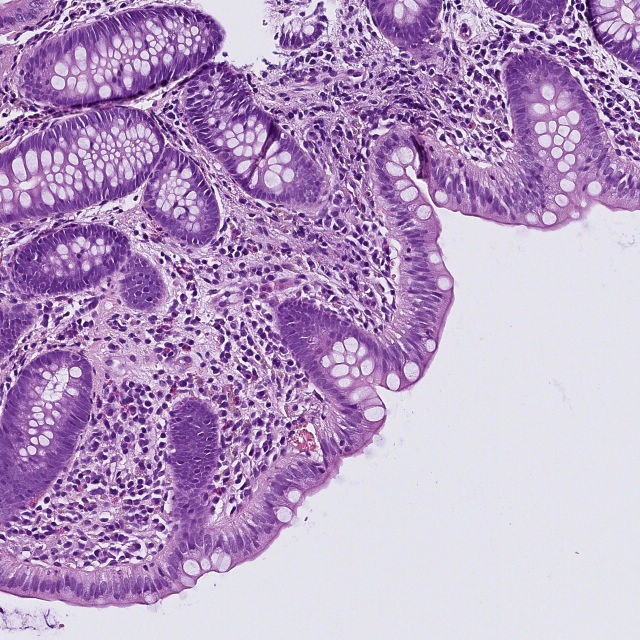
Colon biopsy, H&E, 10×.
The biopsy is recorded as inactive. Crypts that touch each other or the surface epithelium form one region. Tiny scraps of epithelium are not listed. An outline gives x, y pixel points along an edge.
Epithelium:
(579, 81) (545, 54) (525, 51) (511, 59) (504, 84) (515, 145) (509, 167) (500, 173) (433, 154) (421, 138) (404, 130) (389, 133) (378, 144) (374, 182) (386, 226) (400, 246) (400, 314) (394, 335) (379, 342) (298, 295) (276, 307) (283, 343) (331, 401) (332, 411) (322, 429) (282, 454) (241, 517) (224, 523) (213, 519) (219, 422) (209, 405) (187, 398) (169, 420) (169, 514) (175, 524) (174, 538) (162, 556) (147, 567) (50, 570) (15, 561) (0, 550) (0, 592) (76, 607) (148, 606) (268, 549) (306, 498) (384, 425) (387, 409) (376, 387) (394, 392) (412, 387) (437, 353) (455, 281) (438, 241) (442, 226) (436, 208) (542, 231) (579, 221) (597, 204) (614, 212) (639, 211) (639, 166) (611, 145)
(218, 22) (182, 5) (145, 6) (80, 26) (25, 56) (19, 85) (29, 98) (88, 111) (0, 155) (0, 227) (113, 203) (142, 188) (145, 210) (173, 238) (206, 245) (222, 218) (203, 173) (151, 115) (123, 104) (213, 59) (225, 39)
(0, 36) (36, 21) (45, 12) (50, 0) (12, 0) (0, 4)
(194, 75) (183, 102) (184, 118) (196, 140) (248, 195) (272, 204) (315, 209) (328, 182) (295, 139) (254, 102) (227, 66)
(324, 15) (315, 11) (307, 16) (291, 19) (279, 26) (275, 31) (275, 39) (280, 46) (288, 50) (307, 47) (323, 34)
(366, 0) (374, 24) (398, 47) (417, 55) (436, 36) (443, 0)
(481, 0) (488, 7) (500, 14) (531, 24) (546, 21) (552, 16) (560, 14) (565, 9) (568, 1)
(585, 0) (586, 20) (595, 40) (608, 53) (639, 71) (639, 0)
(9, 265) (23, 291) (41, 296) (77, 294) (117, 277) (126, 305) (150, 313) (168, 292) (160, 271) (132, 248) (127, 235) (103, 224) (46, 232) (21, 246)
(80, 353) (53, 350) (38, 356) (7, 396) (0, 425) (0, 528) (8, 514) (38, 501) (73, 458) (91, 415) (95, 385) (91, 365)
(24, 304) (0, 305) (0, 363) (35, 322) (34, 311)
Epithelium makes up about 50% of the tissue, in 11 regions, 8 cut by the border.